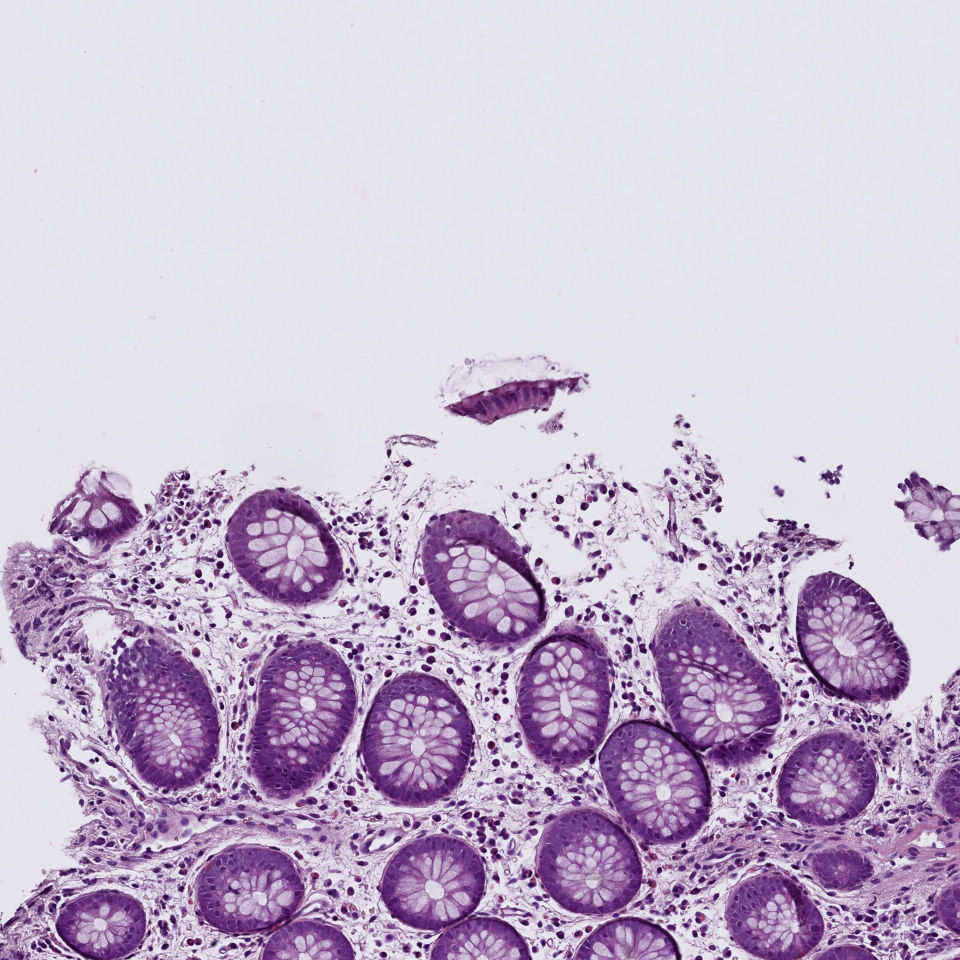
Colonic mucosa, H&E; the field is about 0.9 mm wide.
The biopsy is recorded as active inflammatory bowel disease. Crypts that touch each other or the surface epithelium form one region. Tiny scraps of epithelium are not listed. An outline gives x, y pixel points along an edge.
Epithelium:
579,380 577,378 515,380 486,392 472,395 450,409 457,415 469,417 486,425 520,412 538,410 550,403 558,390 577,390
89,472 56,502 48,528 57,537 85,540 92,549 103,552 128,536 143,514 133,501 120,495 108,477
245,500 226,537 240,576 261,595 293,608 327,599 342,578 344,562 319,515 283,490 264,490
441,515 427,527 422,550 424,576 439,607 478,642 505,647 526,643 543,628 548,607 515,540 493,517 472,511
900,482 897,488 905,497 896,499 893,505 906,522 913,524 919,537 932,539 940,552 949,551 959,540 959,493 929,480
155,637 120,658 107,681 118,739 139,776 180,791 209,772 222,728 203,673 170,642
580,627 541,641 521,669 518,705 526,744 558,771 595,753 611,715 608,650 597,635
691,603 661,625 652,645 673,726 625,721 600,757 624,821 662,846 692,838 709,820 705,762 727,769 755,763 773,745 783,714 777,682 717,613
811,577 796,611 796,638 805,666 837,698 867,704 895,699 909,681 911,660 869,592 838,573
319,641 300,641 273,654 260,674 250,766 264,793 281,802 327,774 356,720 352,673
408,671 376,695 364,722 360,749 375,788 399,804 417,808 444,799 461,784 475,746 475,728 465,705 447,683 428,673
838,730 827,730 804,741 791,753 777,781 781,806 792,818 812,827 830,828 857,818 874,798 879,781 874,759 864,744
958,763 946,770 939,778 935,786 934,798 944,812 959,821
65,908 56,928 66,945 86,959 122,959 142,944 147,917 131,896 99,890
196,879 200,914 211,926 237,935 276,931 262,959 356,959 350,942 335,927 314,920 288,922 306,889 293,861 281,851 233,845
391,859 383,873 381,898 404,924 444,931 431,959 532,959 512,925 472,915 485,894 487,879 470,845 433,835 410,842
569,810 540,840 537,871 542,884 569,912 591,917 611,914 632,901 640,889 644,871 638,850 622,827 601,811
739,884 727,900 725,921 741,949 762,959 801,959 820,943 824,920 800,886 780,874 757,875
812,861 812,870 823,886 842,892 861,886 874,870 861,853 847,848 830,848 818,853
959,882 945,890 936,905 946,927 959,935
574,959 683,958 674,938 661,926 640,917 622,917 597,929
815,959 877,959 877,958 863,948 850,945 842,945 831,948
Epithelium makes up about 40% of the tissue, in 22 regions, 9 cut by the border.